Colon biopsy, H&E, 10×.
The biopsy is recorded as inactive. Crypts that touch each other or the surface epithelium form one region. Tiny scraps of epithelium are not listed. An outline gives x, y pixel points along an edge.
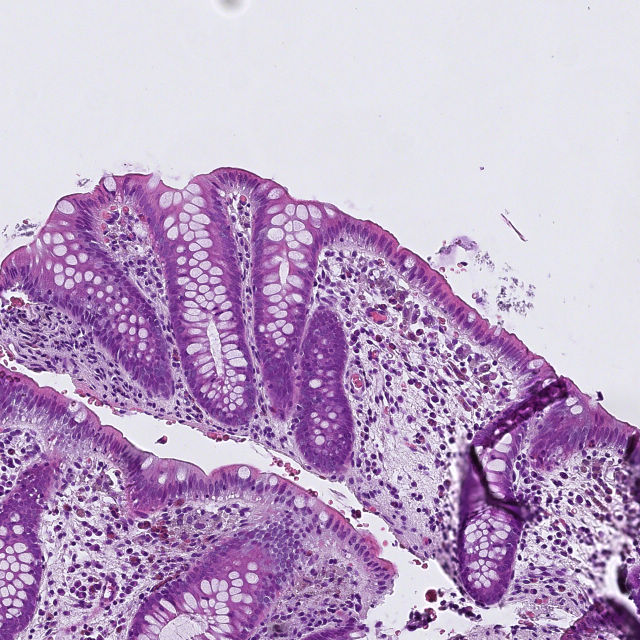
Epithelium makes up about 50% of the tissue, in 5 regions, 5 cut by the border.
Epithelium:
0,266 1,292 21,292 71,316 142,388 167,397 173,373 154,308 101,238 109,208 132,209 164,268 169,320 190,391 211,417 237,427 252,417 258,392 228,205 234,197 249,200 253,334 272,413 280,420 293,418 295,441 306,462 337,474 346,468 356,438 344,387 349,353 344,329 332,311 324,308 307,321 323,250 362,250 382,258 518,383 518,400 475,437 461,469 456,560 459,578 477,603 497,603 514,573 525,520 516,499 514,461 527,423 536,414 547,411 531,443 536,467 551,471 583,450 611,451 635,471 639,496 637,428 593,405 543,357 492,325 441,274 379,225 330,203 296,199 277,182 251,171 222,167 183,188 151,174 106,175 92,190 63,197 34,239
0,364 0,425 30,425 58,448 72,446 100,455 122,475 133,510 147,513 227,499 261,508 259,526 223,539 184,576 166,582 147,599 127,639 160,639 180,617 205,620 205,629 186,639 247,639 293,585 311,540 355,562 374,595 383,596 392,588 396,571 381,556 375,538 311,490 245,463 206,473 189,462 143,451 82,402
48,465 27,469 0,507 0,639 16,639 38,605 45,569 41,524 54,484
355,628 349,623 328,627 303,639 353,639
631,617 616,604 603,602 569,627 560,639 592,639 603,631 614,629 617,622 626,626